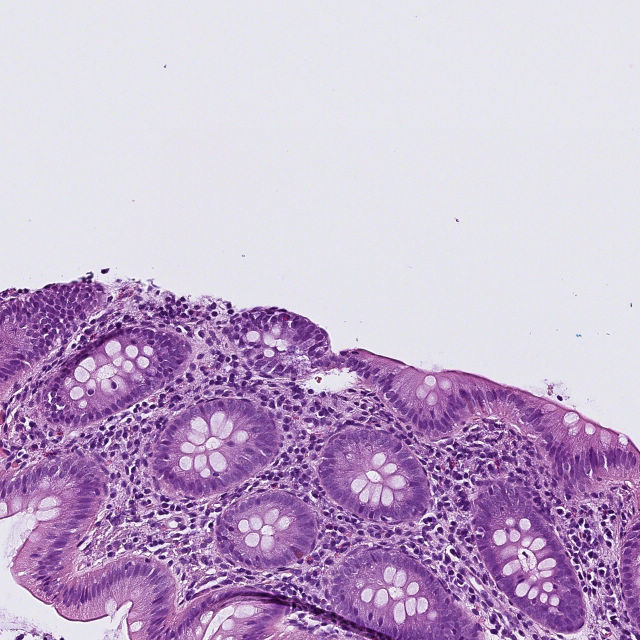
Colon biopsy, H&E, 10×.
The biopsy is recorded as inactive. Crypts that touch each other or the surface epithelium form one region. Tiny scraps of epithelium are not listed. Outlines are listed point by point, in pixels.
Epithelium:
(100, 293) (86, 283) (60, 283) (0, 305) (0, 404) (8, 390) (51, 352) (61, 335) (102, 303)
(191, 346) (160, 329) (127, 327) (102, 335) (70, 357) (49, 381) (43, 394) (45, 416) (56, 426) (76, 430) (119, 413) (181, 374)
(233, 321) (230, 341) (264, 376) (297, 381) (346, 369) (429, 438) (442, 437) (477, 416) (502, 417) (533, 438) (567, 491) (579, 494) (602, 480) (629, 482) (636, 512) (621, 546) (621, 588) (639, 629) (639, 449) (629, 438) (554, 401) (473, 373) (426, 371) (364, 349) (336, 353) (323, 329) (284, 308) (254, 308)
(0, 466) (0, 520) (29, 511) (54, 512) (36, 521) (12, 571) (22, 587) (62, 617) (93, 621) (105, 617) (110, 604) (119, 610) (129, 603) (130, 639) (340, 639) (290, 635) (281, 629) (288, 601) (249, 587) (215, 591) (178, 613) (178, 588) (170, 570) (141, 554) (77, 574) (75, 558) (108, 487) (97, 464) (70, 457) (21, 471)
(273, 418) (238, 399) (193, 406) (157, 440) (153, 473) (175, 493) (203, 498) (254, 475) (277, 454) (281, 437)
(285, 492) (271, 491) (232, 506) (215, 531) (221, 553) (261, 571) (302, 558) (315, 542) (316, 520) (309, 507)
(328, 444) (318, 473) (337, 503) (372, 521) (403, 523) (425, 513) (430, 502) (428, 479) (399, 441) (366, 428) (348, 430)
(492, 482) (478, 495) (473, 519) (487, 568) (527, 616) (561, 634) (578, 631) (587, 607) (563, 547) (536, 512) (528, 488)
(332, 574) (341, 624) (371, 639) (486, 639) (440, 581) (408, 557) (354, 551)
Epithelium makes up about 55% of the tissue, in 9 regions, 4 cut by the border.